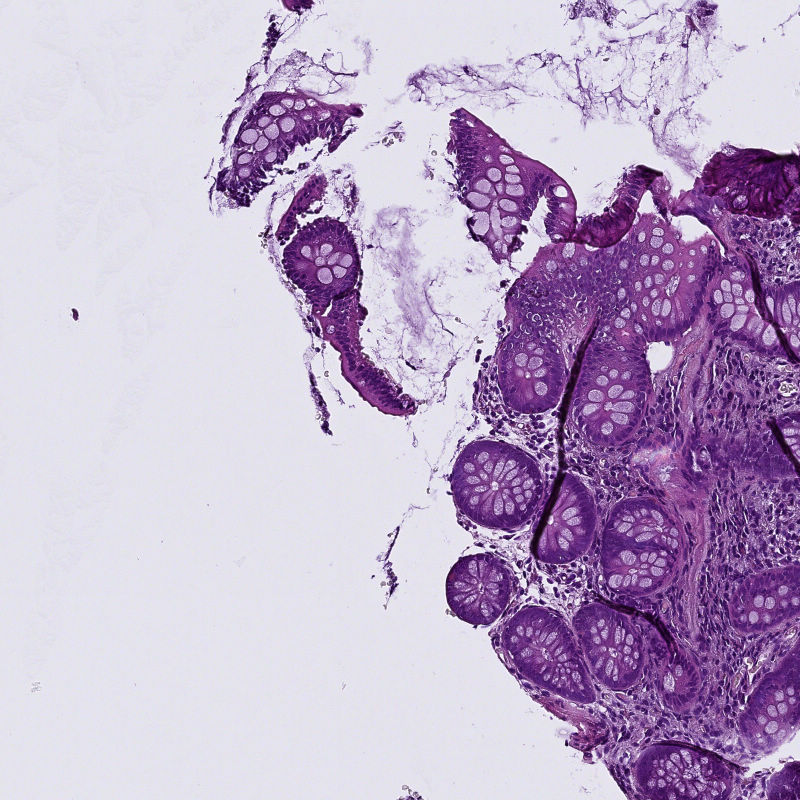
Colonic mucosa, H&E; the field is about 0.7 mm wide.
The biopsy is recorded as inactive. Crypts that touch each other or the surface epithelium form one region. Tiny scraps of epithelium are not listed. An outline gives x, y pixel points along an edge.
Epithelium makes up about 50% of the tissue, in 11 regions, 6 cut by the border.
Epithelium:
360,109 327,102 302,89 265,93 239,127 232,146 232,167 226,176 229,190 237,194 255,189 298,146 316,137 331,135 328,150 333,151 350,132 341,134 345,120 360,117
455,109 447,152 456,155 461,201 472,212 467,225 496,261 522,246 541,198 547,201 549,241 505,299 511,329 498,356 498,384 512,408 538,414 558,401 565,360 553,334 585,336 568,405 580,432 606,447 630,438 653,389 650,346 680,337 702,319 714,339 799,364 799,281 768,284 716,232 685,241 672,223 691,216 711,229 715,210 799,222 799,156 733,146 678,196 662,172 639,165 603,214 580,217 562,177 469,111
311,175 293,198 275,233 280,245 286,245 283,254 286,274 306,295 324,339 339,354 345,379 360,396 384,414 395,417 412,414 415,401 374,363 361,343 364,309 360,304 357,281 362,262 355,236 343,222 324,217 302,228 290,240 290,235 299,225 296,216 303,218 309,214 310,206 320,200 328,184 323,175
464,449 450,476 461,512 493,530 516,528 538,513 530,545 538,560 563,565 585,553 598,518 591,494 576,476 562,473 546,485 535,461 504,441 477,441
625,499 612,509 602,532 601,574 614,600 584,607 573,620 589,664 563,619 538,606 523,609 507,623 503,647 527,679 581,704 596,695 591,672 619,691 636,683 649,662 664,704 679,712 700,692 698,670 671,638 647,633 631,614 680,570 692,543 683,521 662,502
799,410 786,412 746,436 708,439 700,446 699,457 704,463 767,480 793,478 799,486
489,552 460,558 446,581 446,600 451,610 463,621 476,626 486,626 495,621 511,597 512,575 505,564
799,563 763,572 738,588 730,602 731,623 737,630 746,634 763,633 799,615
799,635 795,647 763,678 740,715 740,734 753,750 772,753 799,727
636,765 637,787 649,799 728,799 733,777 718,756 696,744 664,741
799,762 788,764 769,782 767,799 799,799